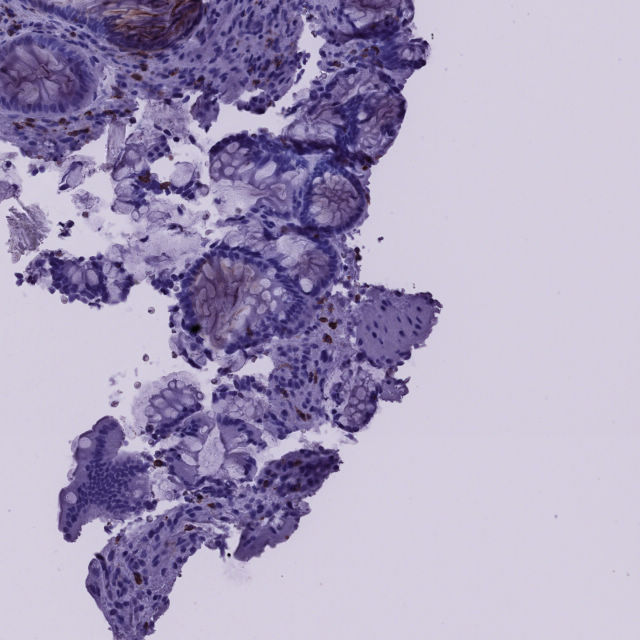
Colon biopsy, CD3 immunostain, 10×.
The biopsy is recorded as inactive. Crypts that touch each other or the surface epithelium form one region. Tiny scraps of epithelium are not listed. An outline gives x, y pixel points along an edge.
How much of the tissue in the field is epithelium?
About 45%.
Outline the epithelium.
0,49 0,107 34,116 77,113 97,90 97,66 55,36 29,34
16,0 39,12 86,29 109,44 131,54 154,53 182,40 194,26 201,0
115,141 106,167 114,186 114,207 119,214 145,216 151,213 158,196 170,194 193,200 203,189 201,173 190,161 182,162 172,179 161,179 153,171 153,166 166,156 168,148 145,128 139,126 126,139
382,70 351,66 311,92 279,141 234,133 210,148 210,180 251,203 234,230 183,274 179,303 191,335 229,356 294,338 311,324 340,274 334,239 359,226 369,209 363,171 386,155 404,119 399,90
210,93 199,96 189,112 190,117 200,128 208,127 218,117 218,106
272,98 268,94 258,92 253,93 246,98 238,99 234,105 238,110 256,115 262,115 270,109
339,0 338,21 351,38 378,40 382,61 390,70 410,73 423,65 425,46 403,18 400,0
47,257 52,285 68,302 118,304 128,298 139,282 138,276 127,269 127,259 122,255 99,253 89,258 66,258 57,251
94,162 88,157 78,155 72,159 64,168 57,192 59,193 69,188 73,189 81,184 86,176 90,176 95,172 93,167 89,167
265,382 249,374 221,382 212,392 213,410 181,428 179,425 203,406 204,394 197,386 180,387 173,379 149,398 146,431 159,437 179,431 177,443 162,459 176,490 233,486 254,473 256,455 263,444 252,424 271,418 275,406 274,391
361,367 346,369 330,392 332,422 348,433 365,428 379,405 379,383
113,418 100,421 74,443 74,466 59,494 58,527 69,542 92,520 128,519 155,506 156,495 147,480 155,459 147,452 127,452 126,433